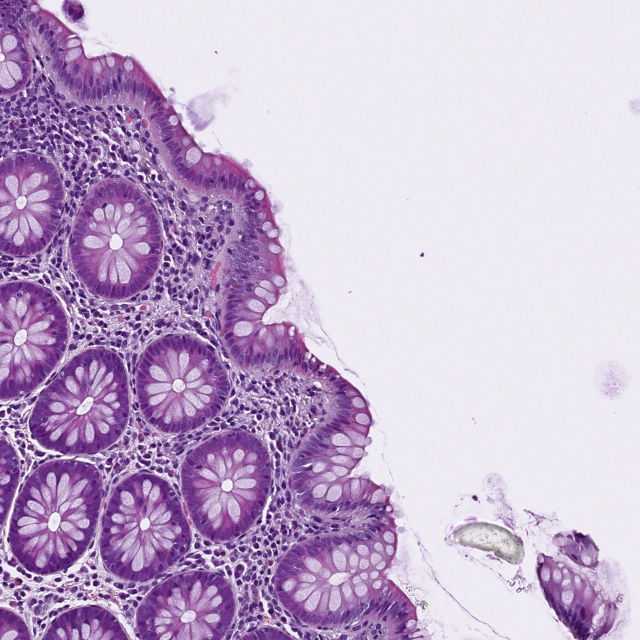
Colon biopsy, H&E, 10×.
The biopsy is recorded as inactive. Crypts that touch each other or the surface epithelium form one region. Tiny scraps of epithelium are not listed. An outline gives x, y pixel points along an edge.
Epithelium makes up about 60% of the tissue, in 14 regions, 9 cut by the border.
Epithelium:
(0, 0) (0, 95) (14, 94) (27, 84) (33, 67) (31, 46) (37, 45) (63, 88) (75, 99) (139, 109) (178, 181) (198, 193) (230, 199) (237, 206) (238, 225) (222, 265) (221, 333) (234, 363) (246, 371) (303, 376) (318, 382) (328, 397) (327, 418) (293, 459) (291, 487) (300, 505) (311, 513) (354, 514) (362, 520) (345, 534) (297, 545) (280, 561) (274, 586) (281, 603) (313, 626) (335, 628) (371, 621) (383, 625) (387, 639) (425, 639) (416, 607) (388, 576) (398, 548) (391, 492) (363, 474) (352, 473) (370, 438) (373, 417) (369, 403) (336, 369) (310, 351) (295, 325) (287, 320) (263, 321) (288, 286) (282, 230) (267, 191) (242, 165) (220, 153) (205, 151) (183, 125) (173, 100) (134, 58) (117, 53) (88, 55) (81, 38) (38, 0)
(30, 153) (0, 164) (0, 249) (18, 257) (49, 243) (60, 227) (65, 196) (53, 164)
(125, 180) (110, 180) (92, 191) (75, 220) (70, 238) (70, 255) (77, 275) (91, 291) (112, 301) (127, 298) (149, 284) (164, 245) (160, 219) (152, 203)
(28, 281) (0, 286) (0, 400) (37, 388) (67, 345) (64, 309) (49, 290)
(113, 352) (94, 348) (77, 355) (41, 394) (29, 421) (40, 444) (67, 455) (91, 455) (121, 436) (131, 400) (124, 364)
(172, 334) (143, 353) (136, 386) (147, 421) (164, 433) (181, 434) (221, 411) (230, 381) (210, 347) (188, 334)
(0, 436) (0, 535) (10, 517) (8, 541) (22, 565) (43, 576) (64, 571) (83, 556) (95, 534) (101, 476) (83, 462) (54, 461) (27, 480) (15, 501) (20, 464)
(149, 473) (137, 473) (123, 481) (113, 491) (102, 518) (103, 564) (115, 576) (140, 583) (168, 570) (186, 554) (192, 542) (187, 520) (170, 485)
(242, 431) (212, 438) (191, 452) (181, 469) (191, 518) (201, 534) (217, 542) (245, 533) (262, 514) (271, 491) (269, 453)
(0, 608) (0, 639) (32, 639) (30, 630) (19, 616) (9, 610)
(129, 638) (110, 611) (99, 605) (75, 608) (56, 619) (43, 639)
(232, 586) (221, 575) (204, 570) (172, 577) (151, 592) (137, 613) (140, 637) (222, 639) (237, 606)
(240, 639) (296, 639) (274, 627) (259, 628)
(560, 534) (555, 538) (557, 555) (538, 556) (539, 586) (550, 607) (577, 639) (601, 639) (612, 629) (618, 609) (589, 576) (600, 567) (600, 550) (587, 534)